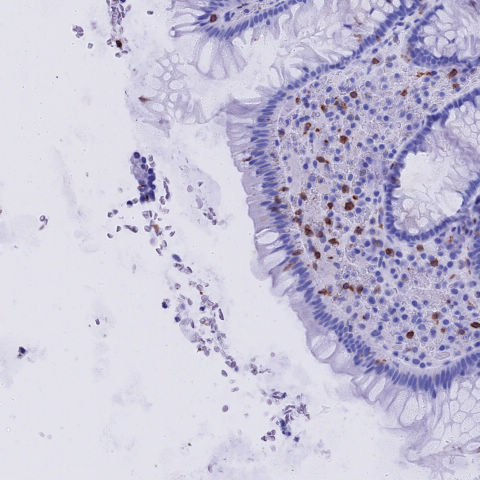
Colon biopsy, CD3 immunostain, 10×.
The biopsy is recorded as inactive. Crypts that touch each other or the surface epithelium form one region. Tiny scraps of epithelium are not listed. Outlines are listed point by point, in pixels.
Epithelium:
(170, 0) (176, 20) (191, 18) (170, 29) (172, 39) (198, 41) (191, 65) (205, 80) (214, 80) (217, 68) (229, 77) (233, 70) (240, 72) (249, 65) (236, 39) (245, 45) (260, 39) (299, 41) (300, 50) (289, 66) (272, 64) (277, 85) (272, 81) (261, 85) (257, 97) (230, 99) (219, 111) (233, 163) (241, 174) (257, 263) (272, 289) (288, 300) (302, 322) (310, 354) (348, 380) (350, 396) (393, 415) (411, 439) (410, 448) (420, 452) (434, 440) (445, 411) (461, 402) (463, 392) (479, 412) (479, 349) (443, 367) (411, 369) (387, 359) (336, 309) (294, 228) (276, 126) (293, 94) (353, 64) (398, 20) (427, 0) (287, 0) (231, 25) (219, 21) (220, 13) (253, 0)
(479, 87) (430, 116) (392, 165) (383, 215) (401, 242) (430, 240) (465, 216) (479, 188); excluding (410, 154) (416, 156) (424, 153) (433, 162) (448, 158) (452, 160) (453, 172) (442, 188) (461, 199) (460, 205) (452, 214) (447, 214) (437, 205) (429, 205) (418, 196) (411, 197) (406, 193) (402, 185) (402, 171) (406, 168) (406, 159)
(437, 0) (407, 37) (407, 61) (431, 69) (478, 64) (479, 0)
(479, 198) (475, 208) (476, 227) (473, 231) (471, 250) (469, 253) (470, 266) (479, 281)
Epithelium makes up about 45% of the tissue, in 4 regions, 4 cut by the border.